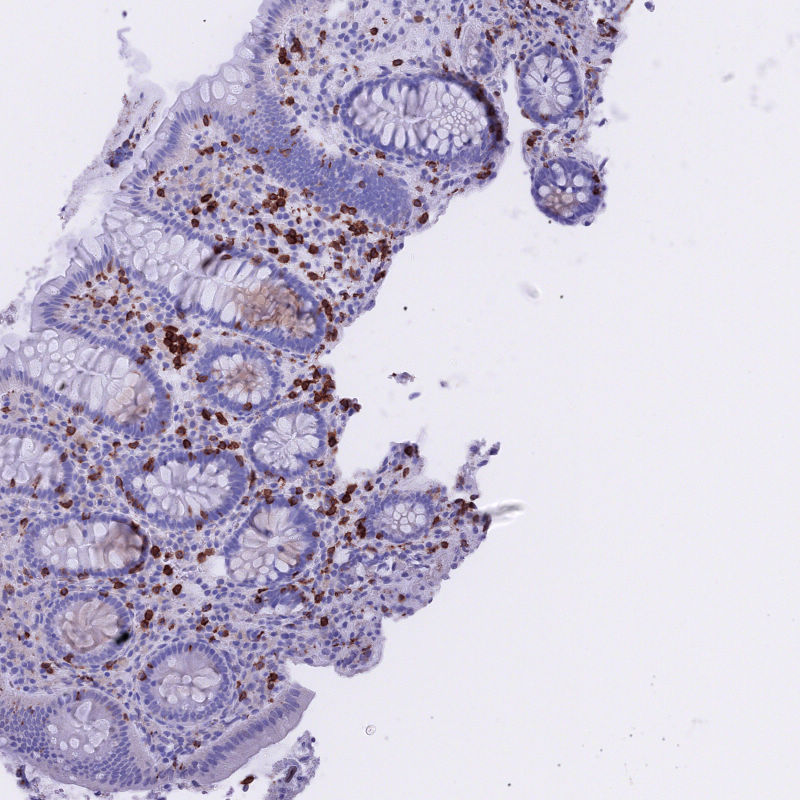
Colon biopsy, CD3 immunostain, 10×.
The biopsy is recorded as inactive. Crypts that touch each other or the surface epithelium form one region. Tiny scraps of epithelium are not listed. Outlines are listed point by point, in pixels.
Epithelium makes up about 45% of the tissue, in 14 regions, 3 cut by the border.
Epithelium:
338,0 265,0 233,59 177,98 148,147 125,144 109,155 110,169 127,175 108,201 95,237 97,250 82,240 72,242 65,273 38,290 29,305 29,334 0,357 0,402 12,388 32,390 133,440 159,436 168,428 172,399 150,358 85,328 68,313 79,293 111,274 135,281 183,316 297,353 317,348 326,317 298,276 163,214 151,203 148,188 181,162 194,133 214,129 274,180 318,204 404,225 412,214 404,182 328,153 285,107 272,81 270,63 287,21 303,11 322,12
490,34 466,27 458,46 460,72 359,83 341,103 341,123 364,144 459,171 498,162 506,152 504,128 480,85 495,62
551,44 532,53 518,71 521,112 539,125 557,125 577,111 583,98 576,65 566,53
561,155 546,162 536,174 531,193 546,216 563,225 576,225 596,212 604,188 588,166
207,346 195,365 195,387 213,406 248,414 274,401 282,374 266,353 239,341
0,414 0,494 35,500 65,496 77,478 66,448 51,436 7,421
249,468 237,454 222,449 174,451 131,463 121,475 119,489 156,526 167,531 194,531 218,521 238,504 249,483
297,501 276,497 259,503 225,542 223,563 231,579 245,586 279,586 236,601 231,607 236,615 291,617 308,607 305,595 285,583 310,563 319,546 317,524
311,403 278,409 251,431 247,454 268,478 295,481 309,473 326,453 328,427 321,411
434,497 427,490 405,490 378,498 359,519 358,531 367,539 391,543 417,540 434,525
20,544 28,565 66,580 127,576 143,567 149,553 145,532 117,514 48,517 32,525
105,591 74,593 58,601 45,616 46,642 64,661 78,666 101,664 129,641 131,616 119,599
0,753 15,766 93,792 142,792 181,781 217,784 286,737 313,694 295,682 210,748 183,763 164,764 145,751 131,719 109,696 81,689 27,697 11,690 0,672
182,641 149,661 139,675 138,689 157,718 197,724 215,716 229,701 230,671 216,648 203,641